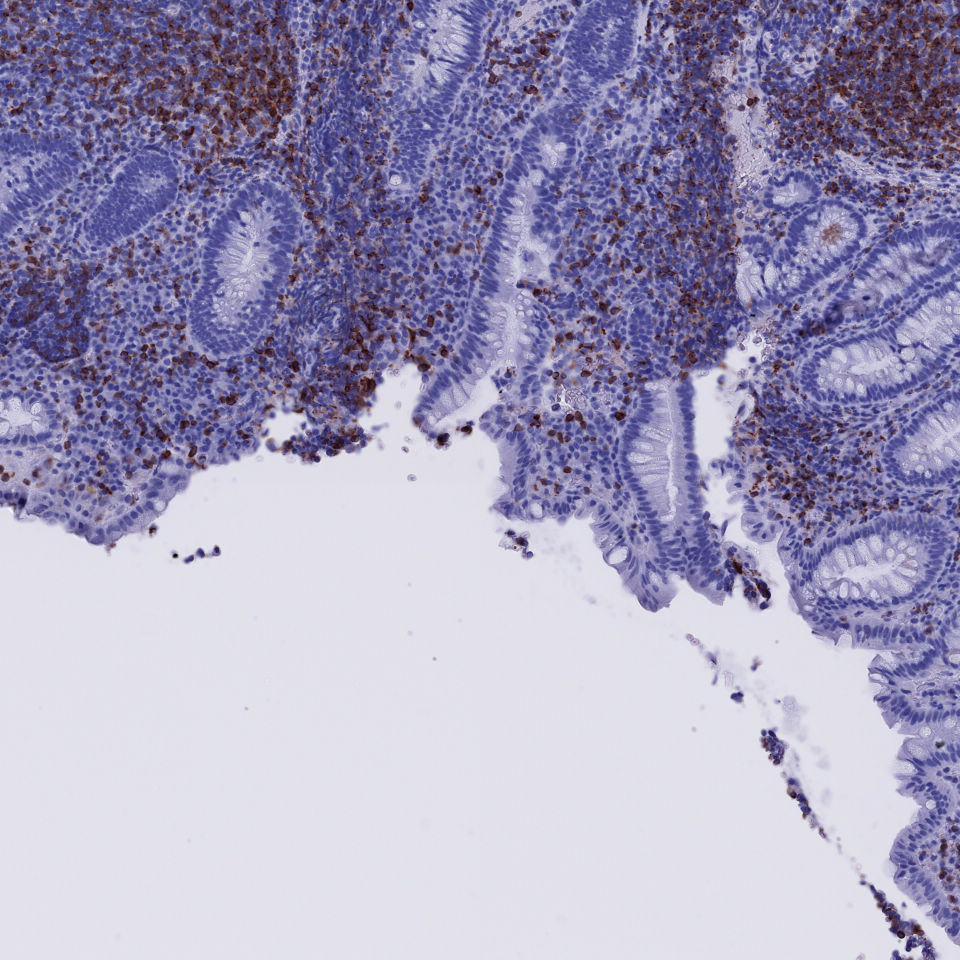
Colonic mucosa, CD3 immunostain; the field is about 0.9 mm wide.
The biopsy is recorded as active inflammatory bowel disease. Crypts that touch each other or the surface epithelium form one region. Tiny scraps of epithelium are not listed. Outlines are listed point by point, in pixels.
Epithelium:
500,0 411,0 388,56 398,132 386,170 390,188 423,180 435,139 480,56 485,21
596,0 568,38 563,98 534,119 505,175 468,327 450,361 418,397 413,423 427,435 463,408 489,373 506,368 514,385 478,420 480,430 497,445 502,492 494,503 496,511 508,520 523,523 551,520 564,525 571,519 589,519 605,562 637,602 653,613 669,605 680,581 716,606 723,606 727,598 733,597 737,579 722,562 719,534 707,499 709,481 724,480 729,503 742,504 741,526 746,537 774,547 796,611 813,632 837,647 847,645 874,654 868,667 873,699 886,724 903,737 896,757 898,789 917,805 889,854 892,878 898,889 959,948 959,903 923,866 920,853 952,809 950,790 936,772 959,763 959,707 925,709 903,690 907,683 943,669 959,672 959,607 935,632 873,618 841,616 856,609 896,608 930,587 950,544 945,525 933,518 893,515 840,534 820,547 806,547 790,521 766,513 757,505 742,458 725,451 703,469 697,451 697,392 692,377 672,362 663,327 643,309 630,318 627,366 635,376 638,407 623,431 619,461 623,479 649,531 649,552 637,551 622,524 600,499 581,491 550,497 539,493 534,484 534,448 511,408 536,406 543,400 545,386 540,367 550,353 554,329 550,310 534,295 519,291 516,284 548,286 565,284 570,278 563,259 558,209 563,202 564,181 574,166 577,131 596,90 631,69 640,23 639,0
73,136 0,134 0,242 79,172 83,154
168,157 141,155 124,168 89,220 86,235 91,242 105,246 128,237 171,205 180,175
266,182 241,191 199,252 190,328 215,355 242,351 256,338 288,280 300,217 289,195
802,171 773,176 763,190 770,209 801,212 778,246 760,235 742,235 734,245 733,289 750,316 805,295 848,263 868,234 854,206 823,198 817,182
959,220 887,235 825,306 825,320 838,325 879,318 959,266
959,276 922,296 884,328 817,352 800,373 803,389 816,401 869,404 928,380 959,348
192,473 183,465 163,464 150,481 141,501 105,526 95,525 83,517 70,513 51,497 27,488 20,478 0,472 0,504 10,508 16,518 32,523 40,522 47,527 59,527 67,535 73,535 86,543 95,543 96,547 109,550 123,538 144,531 159,518 170,502 186,490
53,402 38,392 28,390 1,393 0,447 31,448 50,439 60,428 60,414
959,387 921,409 886,446 883,460 899,481 937,487 959,478
Epithelium makes up about 30% of the tissue, in 11 regions, 8 cut by the border.